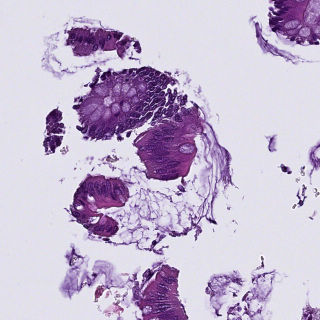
Colon biopsy, H&E, 10×.
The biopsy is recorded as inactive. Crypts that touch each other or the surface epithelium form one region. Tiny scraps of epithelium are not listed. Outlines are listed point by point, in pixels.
Epithelium makes up about 40% of the tissue, in 6 regions, 2 cut by the border.
Epithelium:
57,109 52,110 45,119 46,136 43,145 47,153 53,153 61,144 65,132 65,126 61,121 61,113
66,41 74,52 82,57 111,51 123,55 130,45 138,53 141,51 139,42 133,37 114,30 95,27 73,28
96,77 77,107 82,132 102,140 150,119 133,142 148,176 162,182 186,177 205,124 196,108 185,107 187,95 168,87 175,81 147,66
271,0 269,25 279,39 293,45 319,45 319,0
91,175 76,191 72,213 89,232 107,238 118,228 117,220 107,211 125,204 131,195 131,185 126,179 115,176
164,266 137,303 141,319 188,319 178,290 179,272 173,267